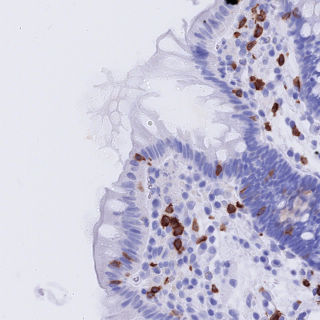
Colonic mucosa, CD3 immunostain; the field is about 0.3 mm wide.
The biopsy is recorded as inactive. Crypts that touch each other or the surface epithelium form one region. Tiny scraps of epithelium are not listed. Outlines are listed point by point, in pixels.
Epithelium:
244,0 214,0 183,25 182,38 167,31 163,36 184,54 158,42 123,81 108,80 119,90 97,113 108,116 127,103 131,148 117,179 104,189 90,228 94,272 104,292 101,319 186,319 132,281 148,232 146,176 169,159 213,182 232,182 261,230 319,271 319,180 298,171 263,137 242,92 216,68 216,43; excluding 144,79 151,75 175,77 182,87 197,84 210,87 212,92 202,96 200,102 216,99 216,105 231,108 214,112 214,121 226,126 216,139 218,142 206,146 202,133 192,136 181,130 170,132 155,111 142,105 142,100 150,95 141,86
275,0 292,39 297,89 319,120 319,0
Epithelium makes up about 50% of the tissue, in 2 regions, 2 cut by the border.